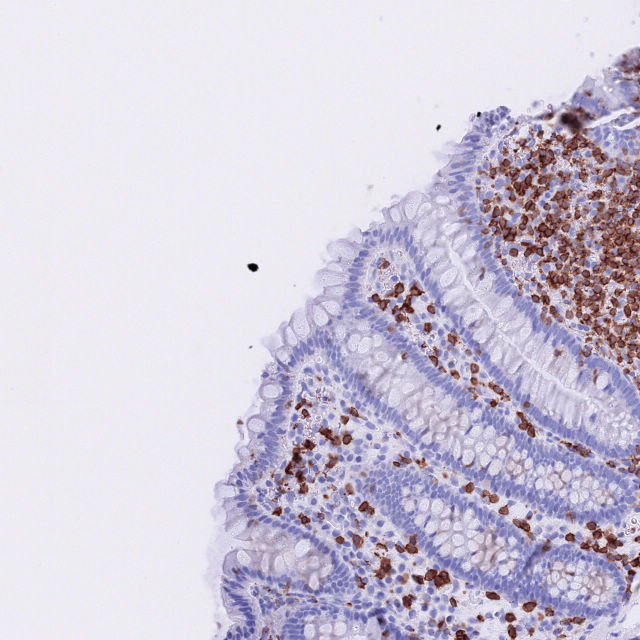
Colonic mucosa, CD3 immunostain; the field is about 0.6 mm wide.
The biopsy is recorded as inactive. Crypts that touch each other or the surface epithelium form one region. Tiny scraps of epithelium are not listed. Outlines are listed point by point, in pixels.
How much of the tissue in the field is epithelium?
About 55%.
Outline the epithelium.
507,106 474,121 435,174 421,201 422,212 410,217 406,197 385,209 382,222 339,242 343,251 321,271 336,280 307,303 304,333 293,319 279,327 281,344 270,348 273,361 257,390 259,411 246,423 248,442 235,451 238,462 215,487 225,532 248,544 234,548 221,565 220,596 232,623 219,639 257,638 258,610 250,594 257,582 337,600 358,589 327,541 273,517 253,492 281,458 297,376 312,361 325,362 426,458 486,487 492,500 519,501 580,526 618,522 636,508 639,494 632,481 515,426 430,359 366,295 366,272 374,256 400,251 496,387 525,413 605,458 639,456 635,383 514,284 499,263 477,206 476,167 510,113; excluding 527,359 534,356 536,362 541,366 546,363 548,357 551,355 552,360 546,370 550,374 558,378 565,387 567,387 569,389 573,389 580,393 586,391 589,399 585,400 577,396 574,396 567,391 564,391 554,381 546,379 539,372 535,370 527,361; excluding 450,246 459,255 461,262 465,268 468,280 473,285 480,289 478,295 490,308 493,315 497,311 499,312 499,314 496,317 497,318 496,320 492,320 489,317 485,309 482,307 481,303 473,296 472,292 460,279 457,278 455,279 452,283 447,286 442,284 441,276 452,267 452,262 448,252 448,248
588,78 571,100 571,108 588,119 581,127 581,138 615,162 639,163 639,84 607,72 601,84
359,474 359,490 412,550 485,591 580,621 617,616 629,585 611,558 531,540 430,474 391,463
279,633 282,639 353,639 356,635 365,639 420,639 403,632 376,611 351,610 330,603 308,604 288,613